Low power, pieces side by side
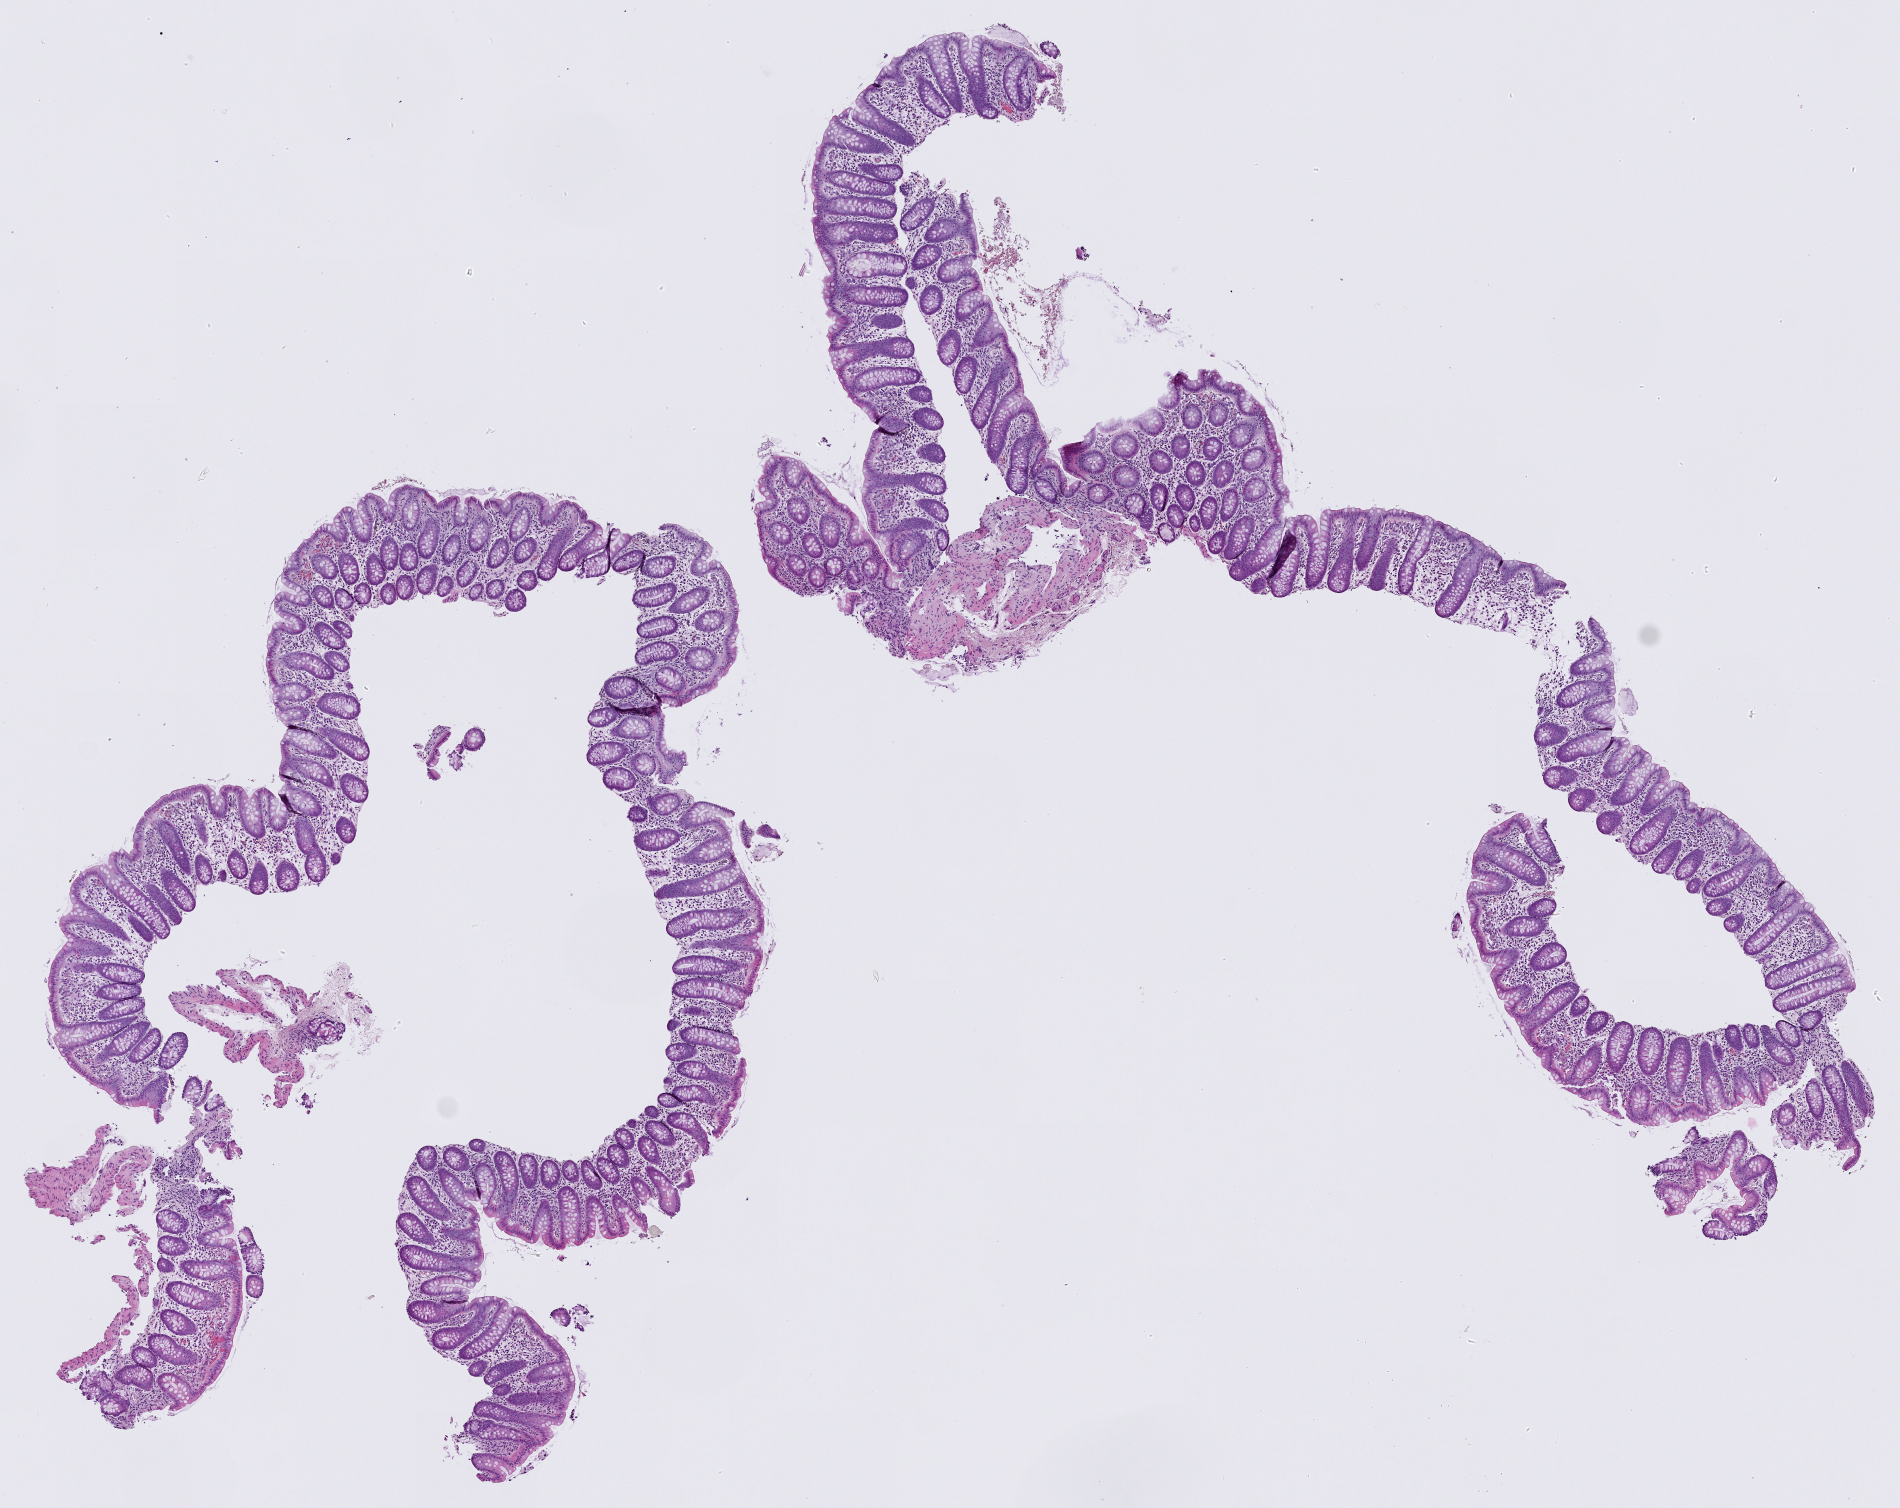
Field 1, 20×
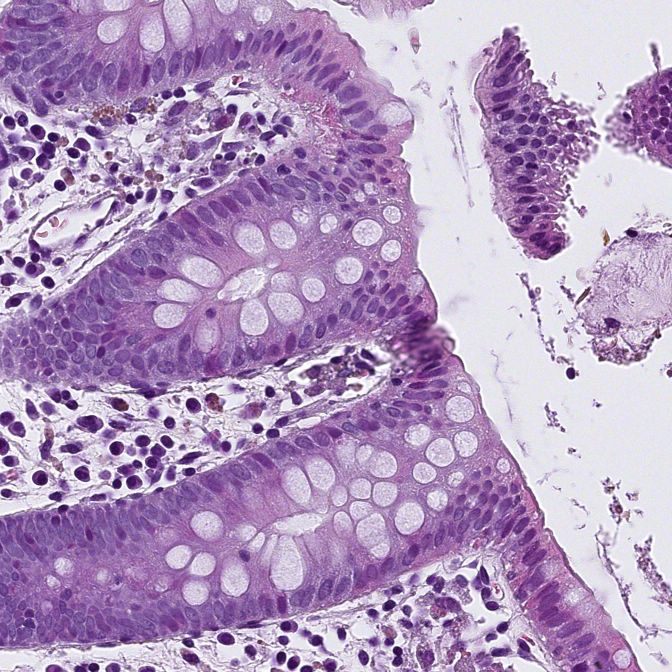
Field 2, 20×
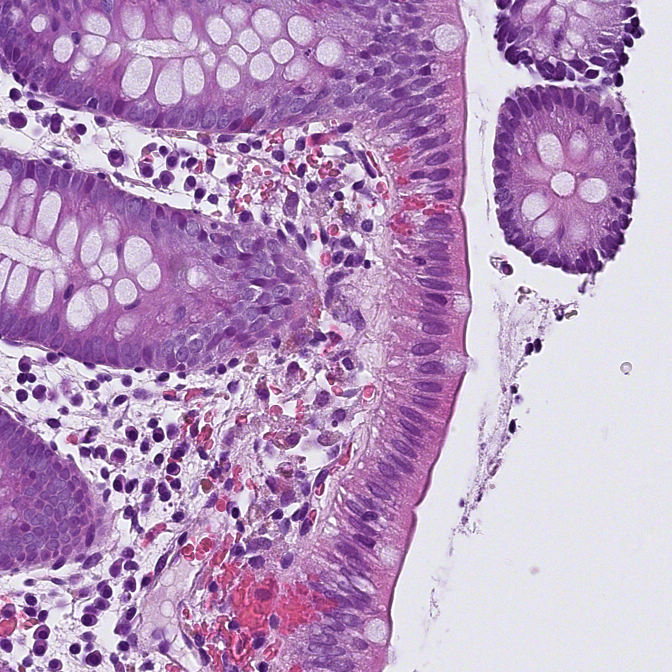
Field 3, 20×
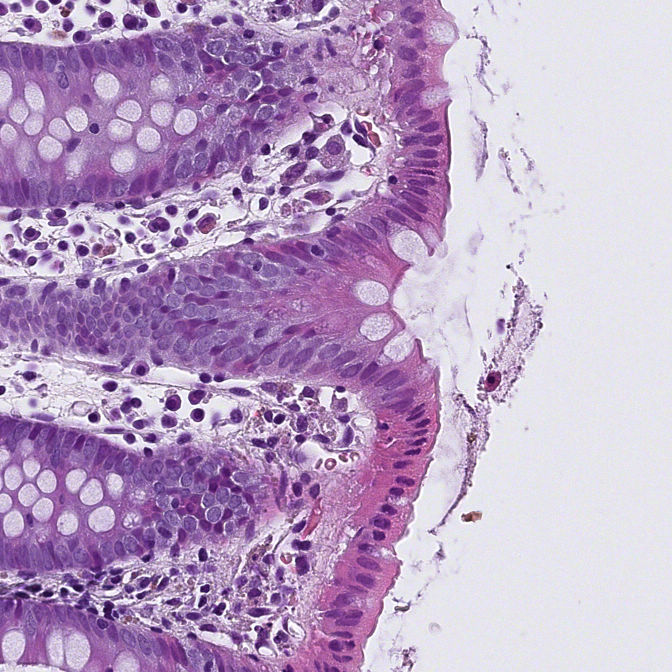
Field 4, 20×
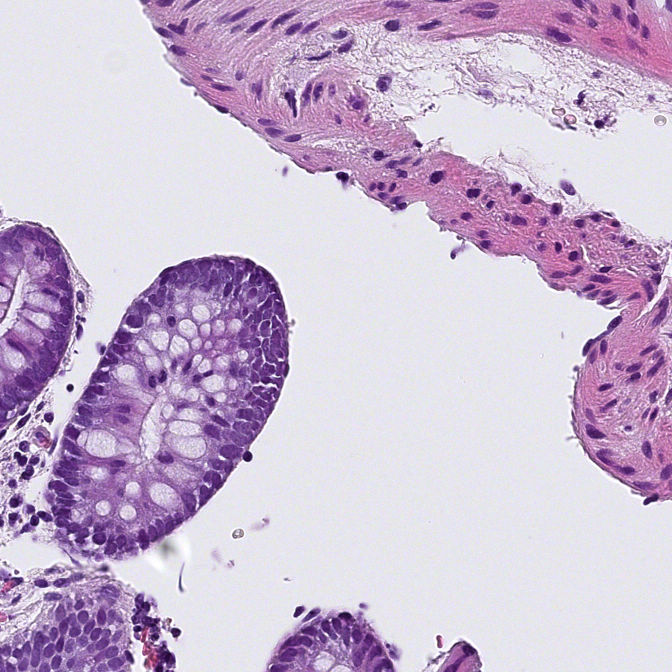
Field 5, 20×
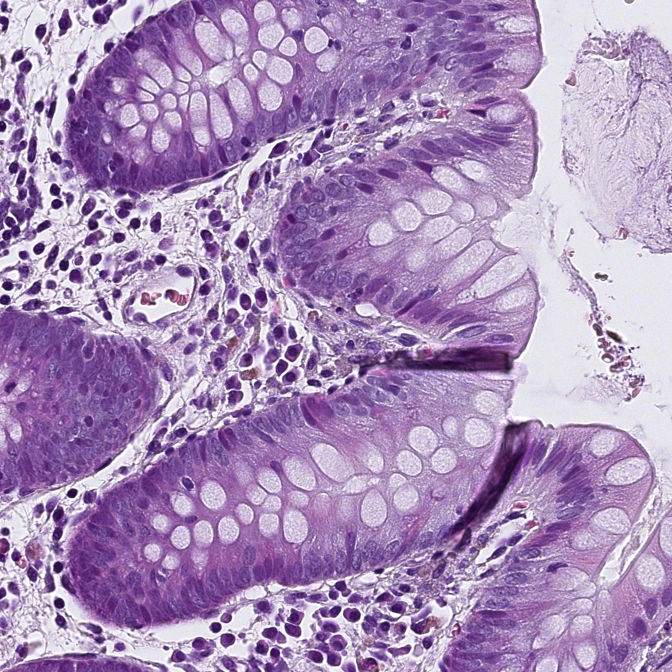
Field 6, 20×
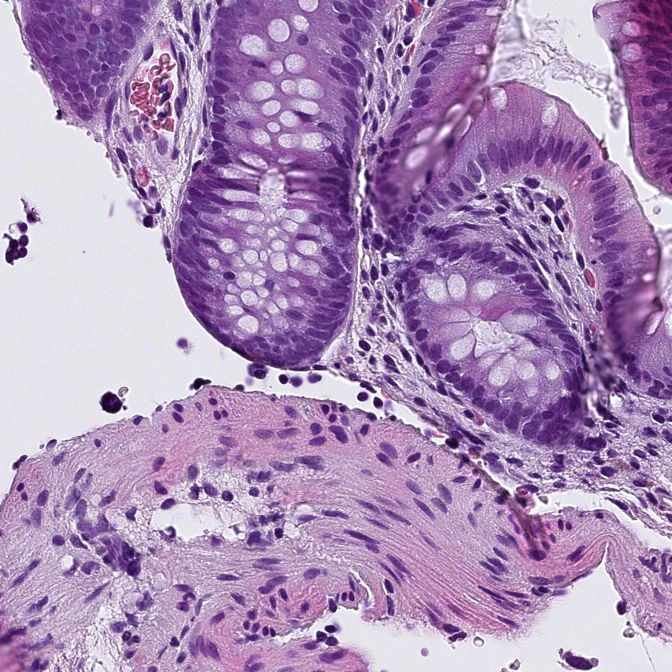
Colon biopsy, hematoxylin and eosin, low and high power.
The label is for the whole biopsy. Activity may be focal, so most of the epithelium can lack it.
No active colitis: no neutrophils within the epithelium.